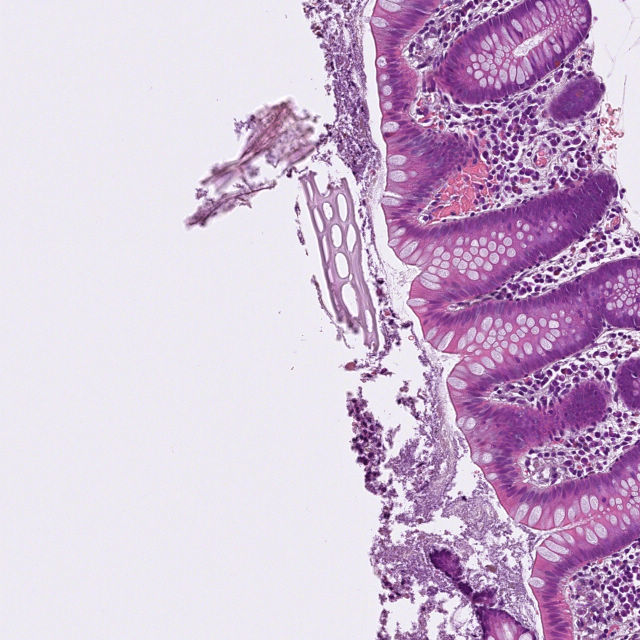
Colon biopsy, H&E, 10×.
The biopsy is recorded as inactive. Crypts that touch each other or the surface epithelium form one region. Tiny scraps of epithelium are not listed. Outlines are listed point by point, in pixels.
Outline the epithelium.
(376, 0) (370, 28) (386, 147) (381, 207) (388, 244) (402, 263) (420, 271) (408, 304) (424, 338) (459, 358) (447, 391) (471, 459) (510, 517) (547, 534) (535, 553) (530, 585) (543, 639) (575, 639) (570, 577) (639, 538) (639, 441) (605, 473) (540, 487) (524, 474) (522, 458) (532, 447) (597, 423) (608, 395) (586, 382) (545, 411) (497, 403) (491, 393) (584, 350) (606, 324) (638, 329) (639, 257) (605, 263) (538, 297) (449, 307) (495, 290) (584, 238) (603, 218) (617, 184) (598, 172) (519, 205) (423, 224) (420, 213) (435, 193) (475, 167) (480, 153) (463, 137) (421, 126) (413, 117) (418, 77) (406, 46) (439, 0)
(589, 0) (525, 0) (478, 25) (447, 53) (438, 74) (442, 87) (472, 104) (529, 89) (586, 40) (593, 24)
(602, 85) (593, 78) (583, 78) (572, 82) (553, 99) (550, 104) (551, 115) (556, 120) (565, 123) (586, 115) (602, 99) (604, 94)
(634, 358) (622, 367) (618, 374) (617, 386) (625, 404) (639, 411) (639, 358)
(428, 554) (435, 567) (450, 577) (453, 584) (471, 601) (473, 613) (482, 626) (485, 639) (535, 639) (532, 631) (508, 612) (492, 608) (495, 589) (487, 586) (480, 592) (474, 592) (468, 582) (461, 581) (463, 568) (456, 554) (446, 548) (441, 551) (435, 549)
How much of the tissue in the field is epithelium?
About 40%.